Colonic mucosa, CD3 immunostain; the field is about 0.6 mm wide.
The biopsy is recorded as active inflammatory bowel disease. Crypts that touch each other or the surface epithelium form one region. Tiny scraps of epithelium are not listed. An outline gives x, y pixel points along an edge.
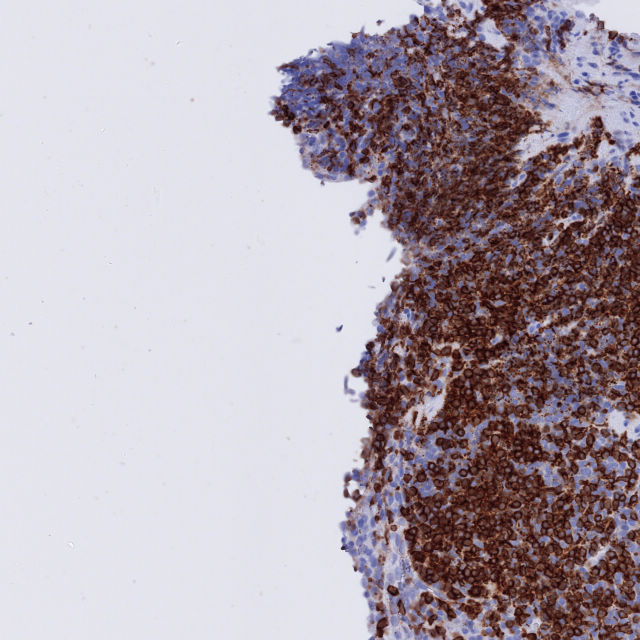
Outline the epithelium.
There is no epithelium in this field.